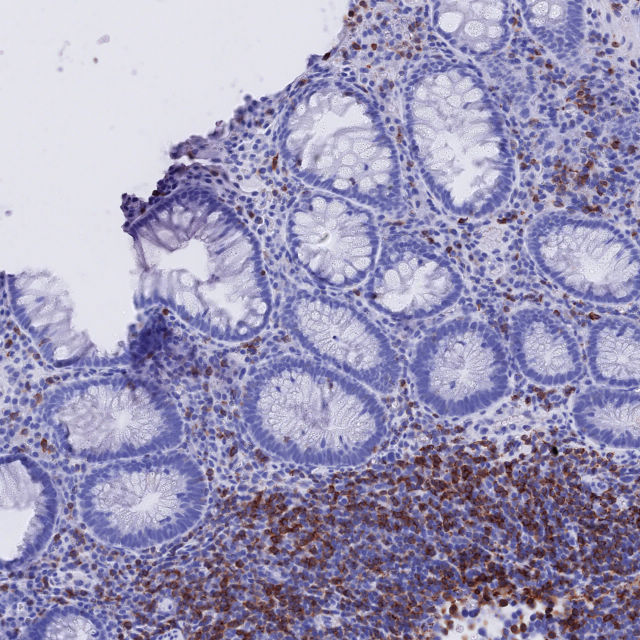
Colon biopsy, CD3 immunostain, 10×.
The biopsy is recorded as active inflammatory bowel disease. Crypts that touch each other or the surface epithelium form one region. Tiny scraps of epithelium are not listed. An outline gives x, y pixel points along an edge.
Epithelium makes up about 40% of the tissue, in 13 regions, 5 cut by the border.
Epithelium:
307,84 277,129 282,160 315,188 288,216 293,263 319,287 355,287 365,280 370,305 397,321 449,308 465,286 450,262 415,238 394,237 381,247 374,219 363,207 389,213 402,204 399,153 377,107 339,80; excluding 433,264 433,266 427,272 422,274 423,284 419,285 419,287 422,288 423,290 421,292 418,292 415,295 413,295 410,301 400,309 395,310 384,302 386,296 388,294 394,294 395,293 399,296 409,294 411,290 411,286 416,280 415,278 416,272 419,271 421,268 426,267 429,263; excluding 368,119 367,122 342,126 323,138 318,137 312,140 315,134 311,131 318,119 326,112 332,112 341,117 353,105 362,108 362,115
424,62 402,94 410,153 445,208 468,217 489,215 507,199 515,175 503,117 488,85 466,64; excluding 473,131 473,141 480,147 491,145 497,149 497,152 491,156 485,155 477,158 473,162 477,168 482,170 470,184 476,189 468,197 456,202 452,194 453,188 448,185 453,182 455,176 462,172 462,169 455,165 452,159 436,159 437,150 432,147 432,144 440,134 449,133 462,138 469,131
429,0 436,32 477,60 511,104 525,103 530,92 502,56 513,0 533,36 562,66 575,69 583,62 586,0
178,188 129,230 138,275 133,304 168,308 225,342 250,339 272,311 262,247 214,190; excluding 203,290 213,289 218,284 230,286 232,290 228,297 231,299 239,299 242,301 242,315 239,318 235,319 228,310 218,306 213,301 207,298; excluding 210,269 208,276 204,280 191,274 185,268 166,271 160,268 155,262 149,260 147,250 150,247 153,247 168,254 172,254 180,250 192,240 195,240 203,245
530,227 528,248 562,290 612,304 625,304 639,295 639,252 614,225 552,212
7,277 13,314 44,358 59,368 129,365 142,361 156,346 157,340 148,329 140,331 131,323 125,342 110,352 102,351 86,332 73,327 73,310 57,293 31,286 35,280 47,277 44,271 22,271
63,385 46,397 44,422 66,453 104,465 81,486 86,524 101,539 132,550 184,534 200,518 208,489 190,457 160,452 183,434 167,391 129,375
298,290 285,301 282,325 332,367 294,357 269,363 244,387 243,419 255,440 282,460 316,467 361,464 387,431 384,409 361,383 392,391 401,374 399,357 382,330 352,304
470,317 456,318 435,328 417,346 412,363 420,399 444,416 466,416 488,408 505,395 509,385 506,353 499,337 482,321
519,311 512,320 510,341 524,373 547,386 576,378 582,370 582,359 568,328 543,310
608,318 590,330 587,355 595,378 612,388 590,389 573,404 573,417 578,428 597,443 639,449 639,393 620,389 639,385 639,326
21,454 0,457 0,482 12,508 32,508 34,513 16,553 9,559 0,556 3,571 23,566 40,553 51,536 58,513 58,493 51,479 36,462
103,624 93,613 67,605 53,608 34,621 23,639 107,639